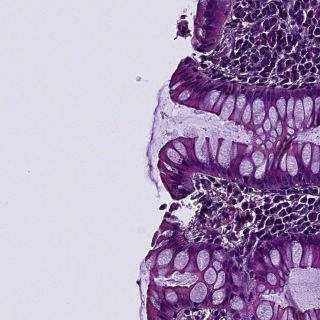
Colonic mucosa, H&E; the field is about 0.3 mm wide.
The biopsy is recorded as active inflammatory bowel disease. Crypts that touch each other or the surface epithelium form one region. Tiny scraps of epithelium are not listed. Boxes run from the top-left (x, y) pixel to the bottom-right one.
Epithelium makes up about 55% of the tissue, in 3 regions, 3 cut by the border.
Epithelium:
(157, 59) to (319, 200)
(192, 0) to (230, 54)
(145, 204) to (319, 319)